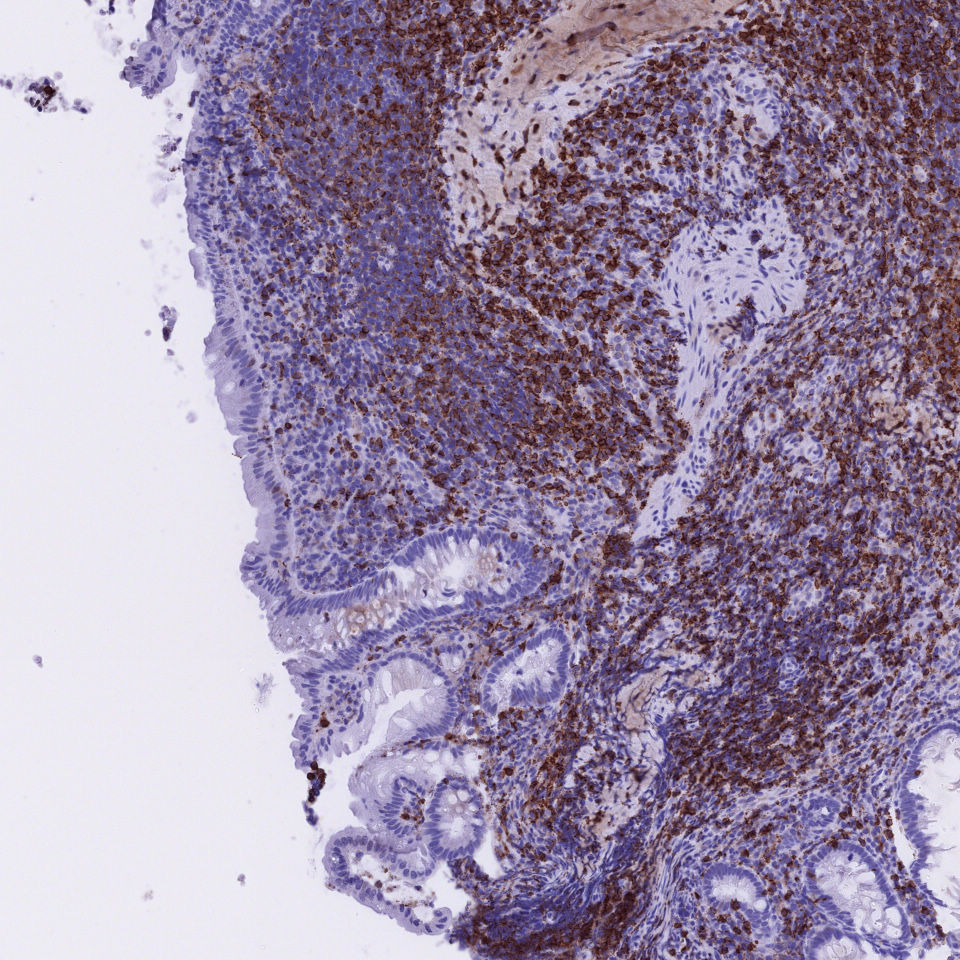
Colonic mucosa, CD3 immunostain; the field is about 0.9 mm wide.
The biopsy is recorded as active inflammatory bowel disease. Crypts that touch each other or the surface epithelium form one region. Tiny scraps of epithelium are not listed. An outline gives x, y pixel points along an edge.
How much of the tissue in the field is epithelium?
About 15%.
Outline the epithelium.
160,36 150,37 128,62 126,76 130,85 139,87 147,97 166,88 177,71 175,51 170,42
195,115 181,162 187,232 196,246 188,255 197,285 204,287 209,282 215,323 205,338 204,355 216,358 208,366 227,427 236,437 233,447 240,460 244,491 258,510 256,540 244,550 241,578 256,592 266,612 272,643 283,653 297,653 285,663 302,700 291,732 296,768 305,771 311,761 331,763 334,757 358,751 368,743 377,711 389,703 390,696 423,691 418,707 409,701 390,717 383,742 349,780 355,798 350,809 362,825 338,832 326,844 322,864 327,884 394,919 411,933 435,935 452,921 448,908 439,907 433,918 425,921 417,913 417,901 388,898 382,881 372,882 368,872 353,868 369,856 401,880 423,883 442,862 481,847 488,826 483,798 467,776 455,770 472,749 445,740 402,749 449,731 457,714 455,694 468,677 473,658 465,647 448,642 425,652 377,657 357,683 357,712 344,725 327,718 325,684 331,676 352,673 379,644 427,620 502,604 530,593 546,572 546,556 515,534 451,528 417,540 394,559 394,566 414,573 406,589 392,570 329,596 309,596 295,585 288,568 294,549 289,488 272,455 265,428 266,385 243,330 215,216 197,187 204,141 201,119; excluding 403,787 407,787 413,792 421,795 428,802 426,817 421,827 399,819 399,815 405,803 405,798 401,792; excluding 449,537 454,538 458,552 461,553 466,546 470,555 476,559 476,573 470,575 468,578 470,584 457,591 449,589 448,583 445,580 437,583 433,581 434,577 437,575 437,569 443,564 441,557 449,548
211,46 219,51 251,46 285,17 295,0 236,0
567,632 551,627 496,660 483,678 479,698 483,710 497,716 520,706 558,700 573,659
945,723 927,731 913,748 898,782 897,818 914,852 914,858 910,865 910,873 914,882 937,905 948,908 959,923 959,882 954,881 953,886 945,891 946,895 955,901 954,906 949,906 923,880 922,871 931,871 937,867 936,857 945,849 940,845 934,846 932,844 938,836 936,832 926,832 928,825 934,821 930,817 936,816 938,809 929,803 924,795 914,792 910,788 911,782 918,780 924,774 927,767 926,763 938,761 949,746 954,747 954,752 959,758 959,725
709,867 700,878 709,908 718,913 739,913 750,923 756,939 770,938 775,932 771,901 758,878 734,864 721,862
839,803 827,797 816,797 808,800 801,810 800,821 802,825 809,830 823,829 836,818
821,846 805,866 808,889 825,911 854,931 823,929 810,941 807,959 863,959 864,943 878,959 908,959 919,935 876,861 846,840